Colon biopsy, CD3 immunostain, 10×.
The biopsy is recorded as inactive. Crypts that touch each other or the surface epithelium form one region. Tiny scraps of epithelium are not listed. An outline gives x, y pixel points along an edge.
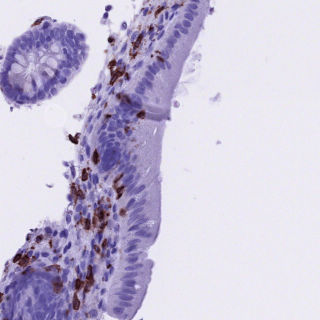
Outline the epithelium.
85,34 61,23 39,26 16,38 6,52 0,72 0,89 6,98 19,105 51,98 71,80 86,59
212,0 187,0 154,57 117,96 93,136 95,165 113,187 123,218 120,262 108,296 109,312 117,319 133,319 148,292 153,273 148,250 162,220 164,131
6,291 2,319 65,319 67,289 62,279 52,272 29,269
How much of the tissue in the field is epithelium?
About 50%.